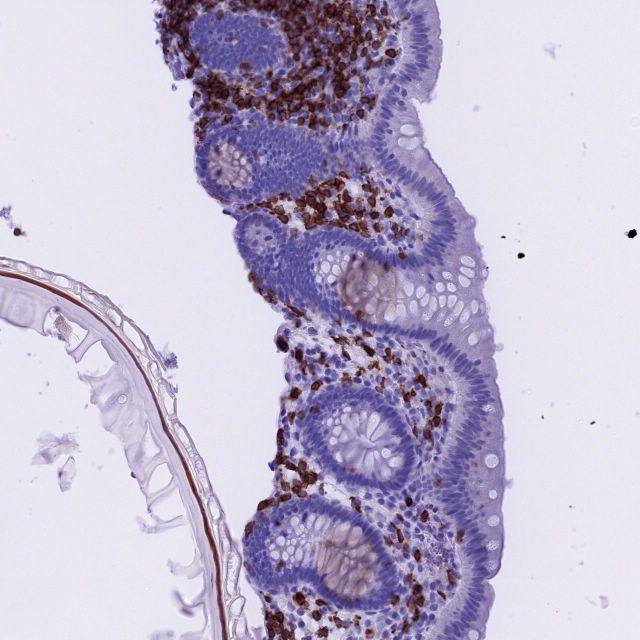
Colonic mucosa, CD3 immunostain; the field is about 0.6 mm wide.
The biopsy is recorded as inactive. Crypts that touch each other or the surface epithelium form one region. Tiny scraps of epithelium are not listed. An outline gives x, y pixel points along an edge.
Epithelium:
(190, 30) (193, 55) (215, 69) (265, 71) (285, 62) (285, 45) (278, 29) (261, 17) (210, 12)
(389, 0) (401, 22) (404, 57) (361, 138) (322, 139) (268, 123) (227, 127) (199, 144) (196, 170) (221, 202) (298, 201) (329, 179) (382, 172) (421, 209) (422, 239) (410, 253) (388, 251) (335, 225) (299, 229) (261, 213) (242, 216) (233, 237) (262, 296) (421, 344) (449, 370) (456, 414) (445, 452) (422, 489) (454, 530) (462, 583) (428, 639) (485, 639) (495, 600) (490, 581) (505, 549) (504, 406) (483, 292) (486, 264) (477, 222) (425, 145) (414, 103) (429, 99) (442, 62) (437, 3)
(299, 411) (303, 446) (340, 483) (397, 491) (408, 482) (415, 441) (398, 409) (378, 393) (341, 383)
(244, 525) (243, 566) (261, 589) (278, 593) (308, 583) (348, 611) (383, 610) (399, 592) (398, 570) (381, 532) (335, 501) (294, 499)
Epithelium makes up about 45% of the tissue, in 4 regions, 1 cut by the border.